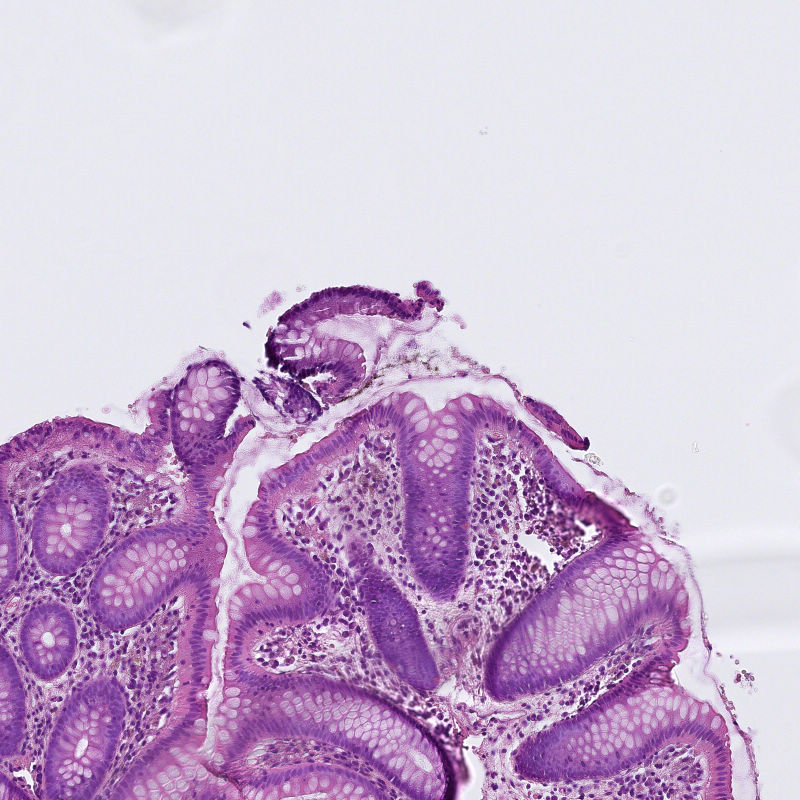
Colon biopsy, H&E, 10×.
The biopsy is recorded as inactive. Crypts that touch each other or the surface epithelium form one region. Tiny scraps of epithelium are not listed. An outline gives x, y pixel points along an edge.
Epithelium:
0,447 0,598 20,571 20,540 8,499 9,477 18,465 72,450 98,452 152,472 172,446 186,477 176,516 125,538 89,587 97,622 116,632 145,621 172,597 182,597 186,606 171,718 109,799 392,799 370,779 333,765 253,765 260,745 291,739 346,750 411,799 457,799 456,758 393,700 348,681 276,674 255,662 255,647 273,627 316,619 333,600 327,575 284,536 278,508 310,491 370,433 391,433 396,440 402,546 415,579 438,602 454,600 467,574 478,442 487,434 514,445 548,491 599,532 599,543 540,590 495,639 484,665 493,699 509,703 574,681 645,628 658,639 650,656 618,685 526,740 514,757 515,770 539,783 604,780 666,746 688,746 707,766 704,799 735,799 726,720 671,676 693,631 685,580 623,511 586,490 534,430 486,394 464,393 432,410 410,391 390,393 262,476 240,531 259,578 241,585 228,601 221,698 214,708 206,691 221,640 221,572 229,549 216,501 257,422 249,415 227,428 242,396 238,372 218,358 192,364 175,385 149,399 149,423 140,433 67,417 38,424
439,292 423,281 416,286 416,301 359,285 332,287 313,294 278,320 266,343 271,366 288,377 271,372 268,383 255,377 255,388 283,418 308,429 332,405 359,388 366,372 363,348 321,327 340,317 355,316 408,323 419,319 426,305 441,311 445,304
96,463 77,464 60,473 34,511 33,552 52,575 74,573 103,543 111,492
524,401 526,410 542,426 559,435 568,446 575,449 585,449 588,446 587,438 581,438 550,405 531,397
57,602 42,602 34,607 22,622 19,633 20,650 26,664 44,683 60,677 67,670 78,647 78,630 72,614
354,535 347,544 346,555 366,610 370,636 391,670 413,690 425,695 438,687 442,677 418,613 377,563 372,545
0,643 0,756 8,758 25,735 28,695 13,656
118,680 98,678 65,701 44,754 46,799 92,799 102,785 126,721 126,693
0,770 0,799 33,799 27,791
Epithelium makes up about 60% of the tissue, in 9 regions, 4 cut by the border.